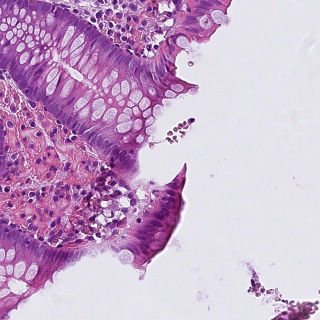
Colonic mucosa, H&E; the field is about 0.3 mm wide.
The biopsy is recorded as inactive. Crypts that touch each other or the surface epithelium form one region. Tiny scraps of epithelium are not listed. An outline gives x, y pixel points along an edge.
Epithelium:
0,115 0,182 6,178 9,169 8,134
0,68 111,168 132,177 155,109 194,87 176,75 177,56 207,41 233,0 187,0 172,34 148,59 53,4 0,0
88,249 80,244 51,246 0,218 0,319 16,309 29,292 43,287 48,271 65,270
184,172 155,193 140,221 127,234 121,246 137,268 149,263 167,246 179,223 185,203 182,195 186,182
Epithelium makes up about 50% of the tissue, in 4 regions, 3 cut by the border.